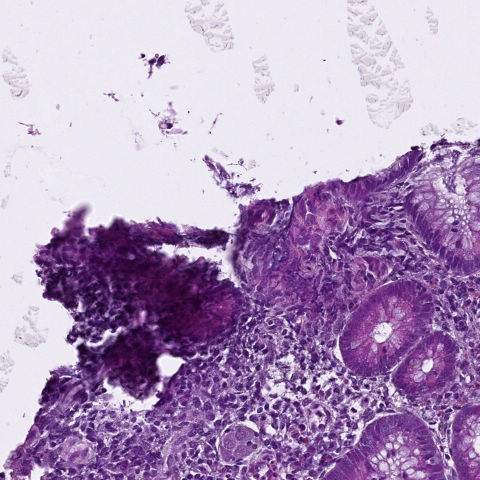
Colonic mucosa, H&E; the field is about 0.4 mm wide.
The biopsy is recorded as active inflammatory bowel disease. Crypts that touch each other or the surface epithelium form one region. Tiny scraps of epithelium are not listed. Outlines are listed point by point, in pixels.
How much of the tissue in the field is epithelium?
About 20%.
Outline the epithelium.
422,155 419,150 414,149 398,157 390,166 349,181 335,179 320,182 315,188 351,203 366,201 404,179 415,168
479,154 466,157 453,171 446,193 422,182 411,188 402,204 436,260 461,275 479,269
238,291 228,289 211,304 191,332 190,337 193,342 213,344 232,332 244,306 242,296
401,280 363,302 340,338 340,350 348,368 366,378 400,362 394,385 416,399 440,391 454,379 459,348 450,336 432,329 435,301 426,286
428,427 404,413 370,424 324,479 446,479
479,405 467,406 453,422 450,451 459,479 479,479 479,453 474,446 479,437